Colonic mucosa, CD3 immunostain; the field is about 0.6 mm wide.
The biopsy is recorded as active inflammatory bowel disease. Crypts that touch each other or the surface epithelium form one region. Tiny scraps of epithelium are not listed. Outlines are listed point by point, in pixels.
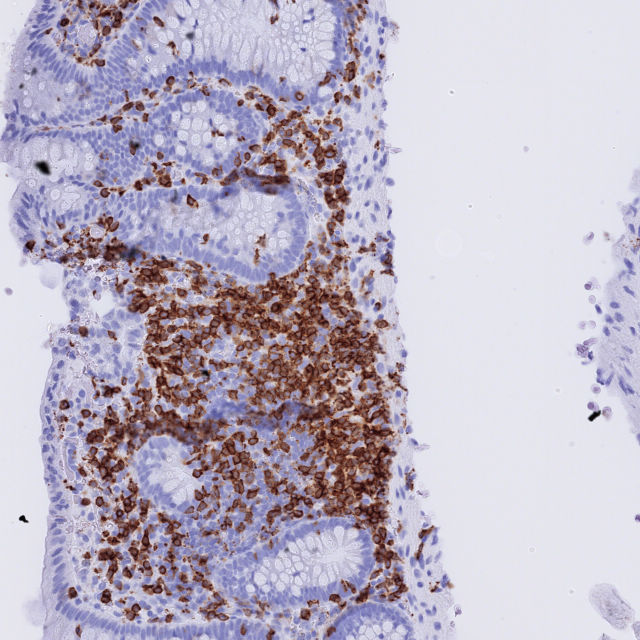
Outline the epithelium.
35,0 1,104 0,159 21,173 9,208 23,251 87,225 251,284 290,277 310,216 291,178 241,170 262,133 244,99 199,88 127,123 78,125 190,78 330,106 347,62 347,0 146,0 85,64 57,44 61,0; excluding 124,190 147,166 155,162 175,163 212,179 216,179 225,173 231,174 231,176 219,186 184,185 181,187 160,187 138,192 126,192
50,336 47,345 51,363 40,401 41,434 38,441 42,478 49,500 39,600 36,603 43,615 41,639 283,639 272,626 247,618 205,623 140,623 116,619 84,604 74,579 72,563 75,532 72,487 63,465 61,439 54,418 54,405 65,369 67,340 62,335
67,270 60,281 62,298 68,308 69,332 79,340 80,351 89,360 89,374 101,383 113,383 128,376 135,369 147,335 144,316 126,302 100,316 91,308 90,300 102,297 101,281 85,272
151,439 133,464 142,492 170,512 204,509 213,498 214,482 199,450 184,437 160,435
374,538 363,523 341,516 304,522 221,566 215,583 241,608 278,611 337,603 355,595 375,572
322,639 417,639 410,618 398,608 383,602 362,602 349,606 326,629
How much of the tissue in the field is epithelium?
About 40%.